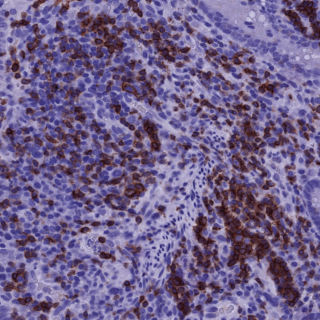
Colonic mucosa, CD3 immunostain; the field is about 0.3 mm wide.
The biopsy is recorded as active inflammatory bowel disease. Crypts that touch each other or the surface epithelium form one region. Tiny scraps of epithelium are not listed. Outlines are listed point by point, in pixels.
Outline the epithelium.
38,0 9,0 0,11 0,85 6,68 10,32 15,22 14,12 20,4
189,0 217,30 294,77 319,81 319,39 288,26 279,17 280,0
313,180 303,189 303,201 315,226 315,232 319,235 319,180
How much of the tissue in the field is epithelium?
About 5%.